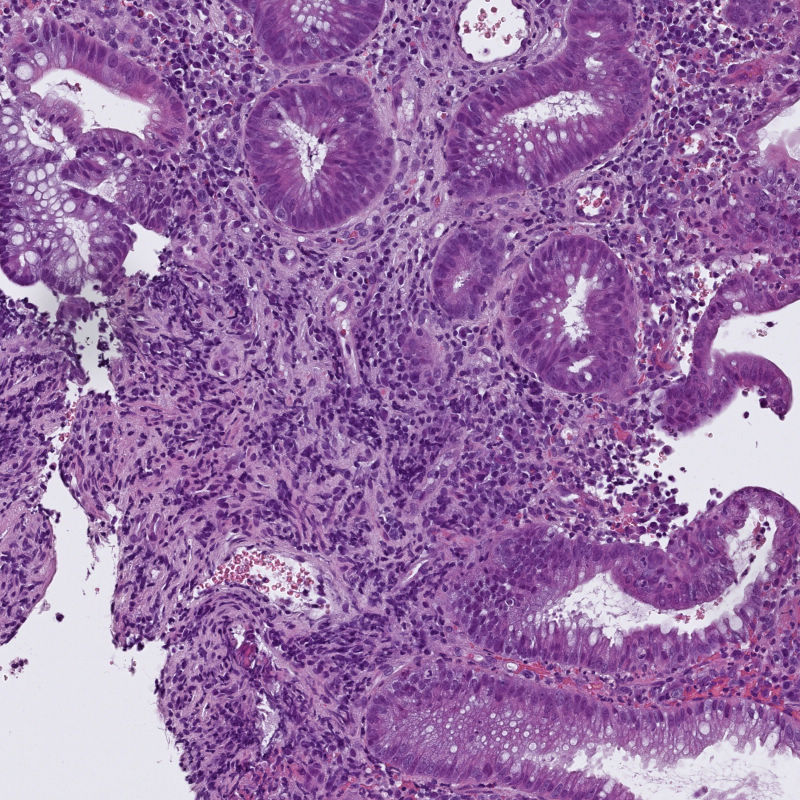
Colonic mucosa, H&E; the field is about 0.7 mm wide.
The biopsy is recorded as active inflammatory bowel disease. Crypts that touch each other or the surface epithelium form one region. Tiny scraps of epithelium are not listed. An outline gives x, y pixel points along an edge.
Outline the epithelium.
30,19 8,45 10,95 0,102 0,267 13,283 66,295 55,323 73,330 99,311 75,296 123,264 131,226 167,225 174,197 153,189 153,173 188,122 148,68 53,19; excluding 31,88 52,71 75,71 124,98 149,109 147,122 138,133 113,127 85,130 83,114 75,104 60,97 42,96
230,0 252,18 266,53 288,68 350,54 374,32 386,0
355,75 275,90 250,114 244,150 252,178 284,225 302,232 340,225 371,206 391,178 393,138 372,90
619,0 575,0 566,46 554,59 499,75 465,100 445,150 456,198 556,184 632,130 652,87 631,52 631,18; excluding 551,109 548,118 543,121 537,120 533,122 527,118 520,126 516,124 514,115 517,112 534,107 538,103 547,104
724,15 731,24 750,28 763,23 771,15 773,5 779,2 794,1 799,12 799,0 727,0
797,76 787,80 744,124 737,141 742,151 739,164 755,186 770,193 799,199 799,160 793,158 785,148 772,142 764,149 760,148 760,143 766,137 765,128 799,101
490,227 477,232 456,232 436,259 433,300 453,319 469,320 476,316 501,277 507,244
551,235 517,274 505,315 509,344 530,370 561,391 624,387 637,352 633,281 600,241; excluding 583,278 587,283 587,287 584,292 584,298 577,306 578,314 581,320 568,326 562,312 567,307 571,296 576,292 576,287 580,279
425,333 416,333 404,342 407,364 420,372 431,367 437,357 436,349
799,282 768,288 742,272 724,281 696,329 688,375 669,388 657,406 656,419 662,429 672,434 692,431 720,413 740,390 753,390 779,419 786,417 794,398 788,377 758,355 724,352 713,344 719,328 730,320 774,312 799,301
799,512 746,487 664,551 531,523 508,532 444,606 476,650 605,675 677,669 751,639 799,547; excluding 774,522 771,550 763,571 748,585 742,602 704,628 689,633 676,627 666,630 647,626 608,636 585,614 573,611 564,617 556,607 578,587 598,576 608,577 622,592 661,611 684,611 712,602 736,581 731,540 743,529 751,510
368,746 410,777 496,783 549,799 643,799 588,766 570,769 577,755 591,759 600,749 664,768 722,741 744,750 772,740 772,752 799,760 799,720 751,701 710,696 623,708 575,687 466,665 401,670 373,693
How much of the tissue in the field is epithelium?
About 35%.